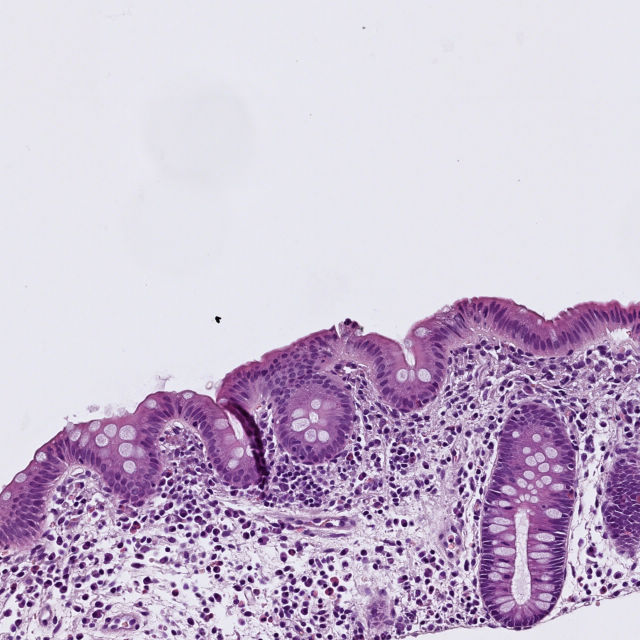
Colonic mucosa, H&E; the field is about 0.6 mm wide.
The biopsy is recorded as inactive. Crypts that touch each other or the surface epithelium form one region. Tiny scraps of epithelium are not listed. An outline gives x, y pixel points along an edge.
Epithelium makes up about 35% of the tissue, in 3 regions, 2 cut by the border.
Epithelium:
639,302 587,302 548,319 509,299 465,298 418,323 405,346 365,333 347,320 241,365 224,378 214,397 192,390 159,391 133,412 65,427 2,490 0,553 25,549 39,539 55,485 72,468 94,471 111,493 129,503 150,498 163,467 161,437 169,424 192,427 220,477 246,488 267,471 263,438 253,417 257,404 271,409 277,437 302,461 326,462 347,444 356,416 349,391 333,373 336,361 357,360 383,400 412,412 440,392 450,350 476,334 493,334 540,356 568,354 623,329 639,343
538,402 518,406 499,434 481,521 479,592 490,615 514,631 539,624 561,598 577,500 577,457 566,427; excluding 518,513 524,513 525,518 528,521 525,540 525,562 530,578 529,597 523,603 519,603 513,594 513,582 516,572 516,560 518,554 518,530 516,523
626,449 606,479 603,517 616,551 630,559 639,548 639,456